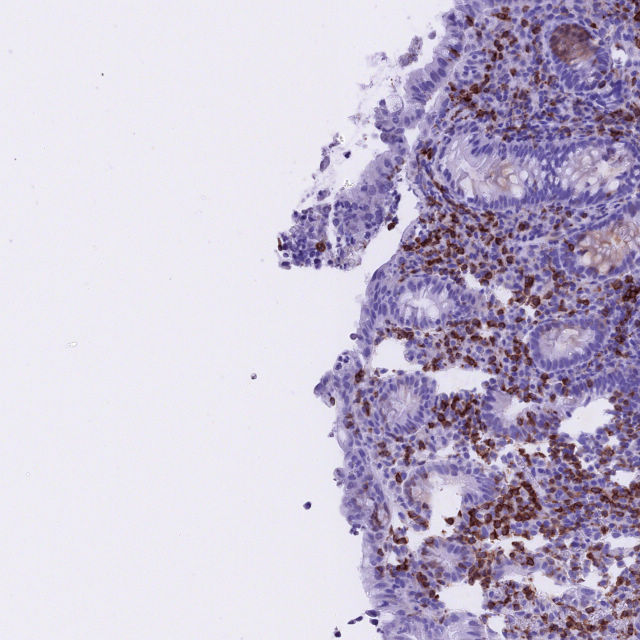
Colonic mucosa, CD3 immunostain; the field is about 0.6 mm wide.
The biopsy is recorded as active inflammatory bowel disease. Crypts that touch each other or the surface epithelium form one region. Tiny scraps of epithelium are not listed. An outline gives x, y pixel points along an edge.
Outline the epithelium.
(547, 0) (453, 0) (453, 6) (442, 15) (444, 33) (432, 51) (431, 60) (407, 75) (403, 92) (391, 96) (389, 105) (384, 98) (373, 111) (373, 124) (387, 148) (368, 164) (357, 183) (336, 199) (332, 222) (339, 233) (347, 236) (363, 233) (383, 219) (383, 200) (394, 186) (410, 152) (405, 132) (421, 122) (433, 96) (462, 56) (466, 35) (475, 22) (491, 8) (541, 4)
(437, 160) (456, 198) (491, 211) (554, 201) (595, 205) (630, 193) (639, 180) (639, 148) (616, 136) (546, 147) (488, 140) (466, 122) (449, 129)
(555, 26) (548, 46) (564, 89) (598, 106) (619, 108) (628, 96) (628, 80) (609, 51) (572, 21)
(639, 201) (623, 205) (569, 237) (559, 250) (565, 268) (577, 276) (606, 279) (639, 266)
(378, 270) (366, 286) (355, 345) (350, 352) (338, 355) (335, 367) (323, 375) (314, 390) (323, 403) (336, 406) (331, 433) (343, 454) (336, 478) (343, 486) (346, 518) (362, 532) (362, 585) (373, 612) (382, 619) (382, 639) (487, 639) (480, 620) (469, 611) (431, 616) (409, 607) (391, 575) (383, 548) (391, 521) (386, 496) (370, 467) (352, 417) (357, 376) (366, 368) (373, 335) (383, 324) (393, 322) (416, 330) (439, 328) (473, 314) (479, 298) (473, 290) (435, 276) (394, 281)
(428, 377) (403, 373) (383, 382) (372, 415) (380, 431) (391, 437) (401, 437) (416, 432) (436, 408) (436, 388)
(639, 371) (634, 368) (624, 371) (616, 369) (573, 384) (554, 383) (549, 388) (549, 403) (537, 409) (525, 407) (514, 414) (508, 413) (513, 404) (512, 392) (501, 381) (492, 380) (484, 386) (479, 399) (479, 415) (489, 432) (496, 437) (516, 442) (539, 443) (556, 432) (561, 423) (585, 402) (596, 398) (627, 396) (639, 387)
(607, 329) (603, 322) (592, 316) (547, 321) (537, 326) (528, 338) (528, 358) (548, 371) (572, 367) (588, 360) (601, 348)
(404, 487) (412, 515) (416, 520) (427, 523) (432, 515) (435, 489) (457, 485) (464, 510) (484, 510) (493, 503) (502, 480) (493, 471) (471, 460) (441, 460) (417, 468)
(418, 548) (418, 562) (421, 568) (442, 583) (457, 583) (467, 577) (475, 567) (475, 555) (472, 549) (451, 537) (431, 536)
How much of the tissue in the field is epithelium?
About 35%.